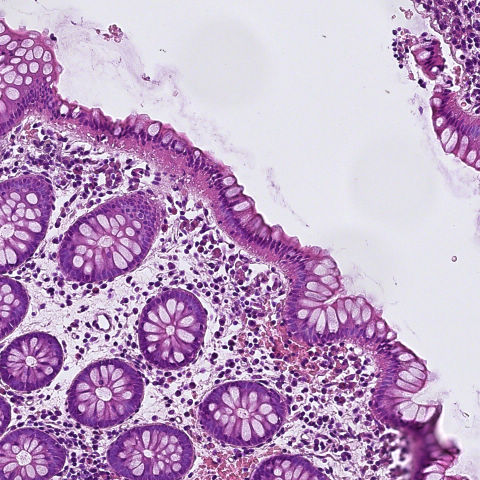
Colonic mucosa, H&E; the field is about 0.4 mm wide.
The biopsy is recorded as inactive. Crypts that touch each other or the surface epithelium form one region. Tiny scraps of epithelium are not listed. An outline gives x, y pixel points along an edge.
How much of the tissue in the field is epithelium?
About 50%.
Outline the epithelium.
0,18 0,138 28,117 43,117 112,148 146,155 170,173 189,176 222,230 283,272 289,289 282,329 289,338 305,346 350,342 373,358 378,375 371,408 379,420 411,439 409,479 470,479 446,473 460,452 453,440 438,434 441,407 414,401 427,383 426,363 397,339 367,299 344,295 341,272 326,251 302,246 281,226 268,224 227,166 165,123 145,114 113,120 99,109 63,98 56,86 61,68 48,42 36,32 14,30
425,32 413,54 427,78 435,82 429,101 433,130 445,152 479,172 479,116 459,104 452,81 444,72 446,63 440,43
39,176 0,183 0,341 22,323 29,308 28,292 4,273 35,253 55,206 53,188
160,204 134,193 112,198 80,217 65,233 58,251 63,272 79,283 98,284 135,270 159,233 163,215
45,331 32,331 16,338 1,353 0,375 12,388 29,393 49,386 60,372 64,353 56,337
118,358 88,365 68,389 68,410 81,425 108,429 129,419 140,407 145,392 142,377
170,289 145,306 137,322 141,352 150,363 178,370 192,362 203,345 208,314 190,292
201,404 203,428 222,443 236,447 253,447 270,440 288,413 282,395 254,380 225,383
0,395 0,479 50,479 57,475 66,460 64,447 32,427 7,433 12,410
108,451 108,465 126,479 181,479 194,466 196,456 187,435 167,423 133,427
252,479 330,479 319,467 298,454 278,454 265,460